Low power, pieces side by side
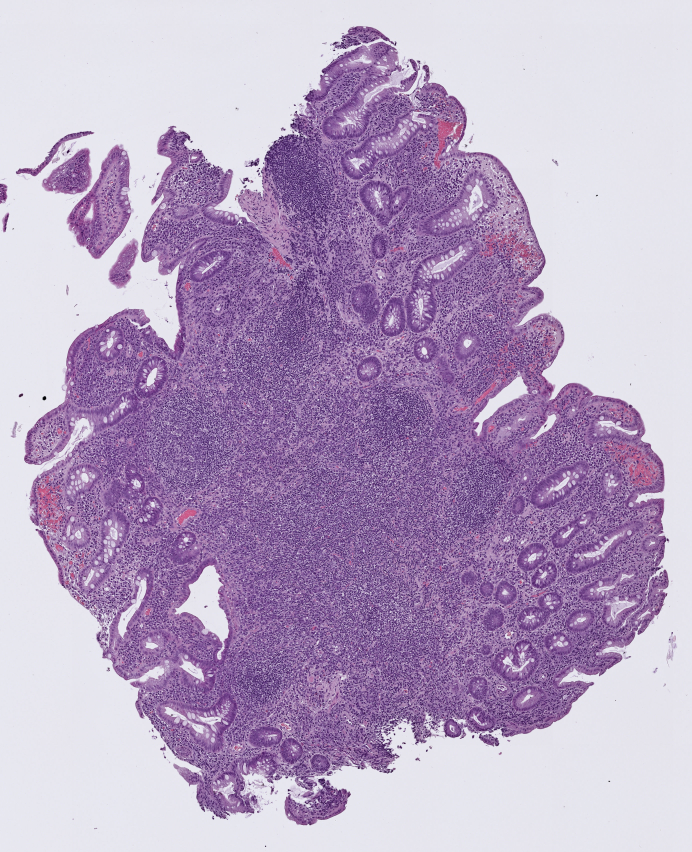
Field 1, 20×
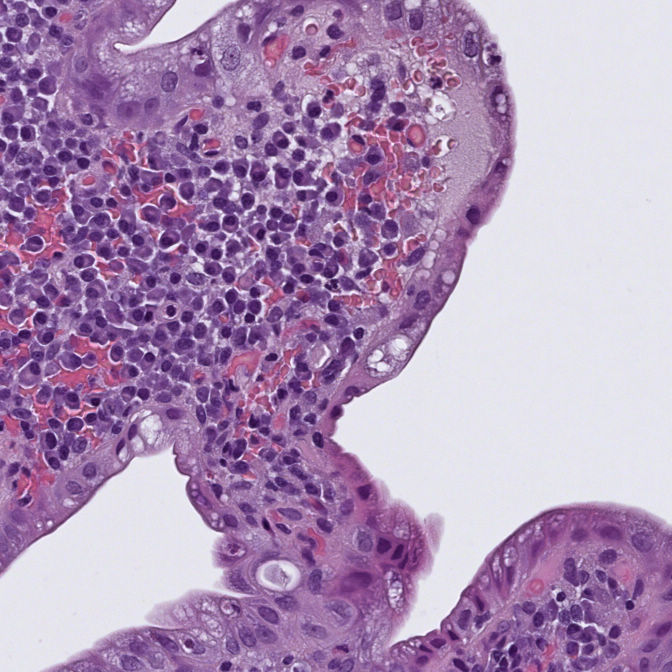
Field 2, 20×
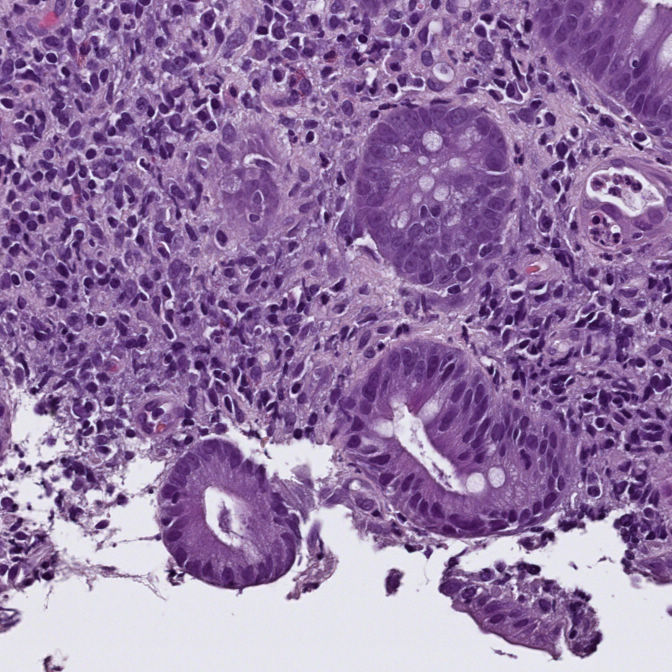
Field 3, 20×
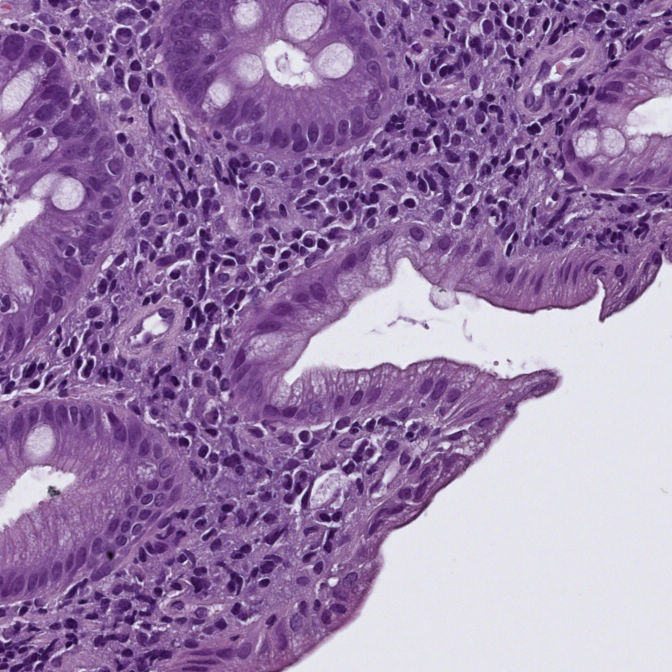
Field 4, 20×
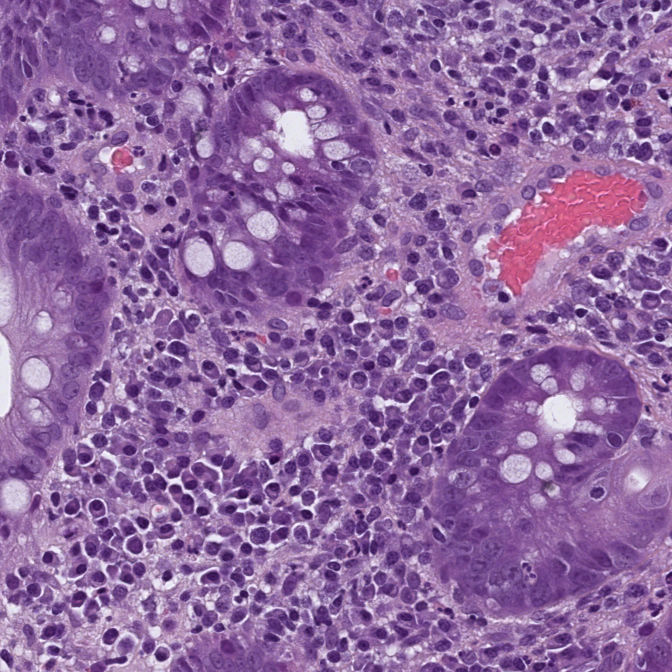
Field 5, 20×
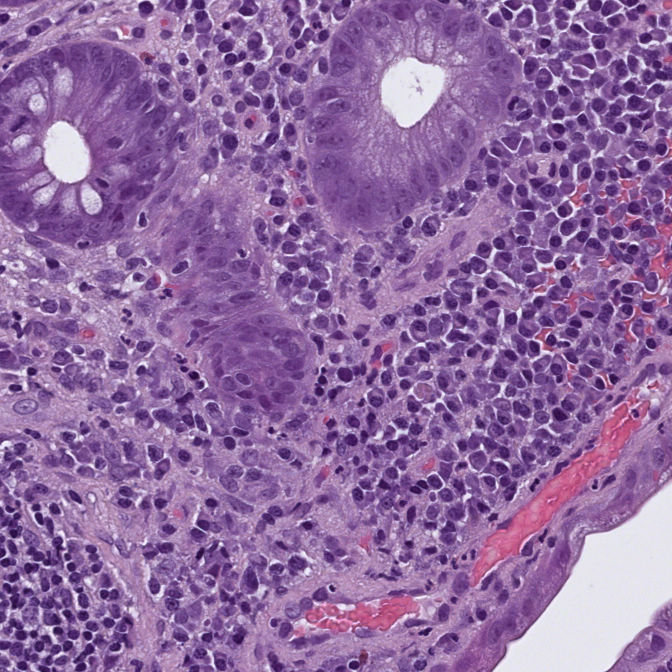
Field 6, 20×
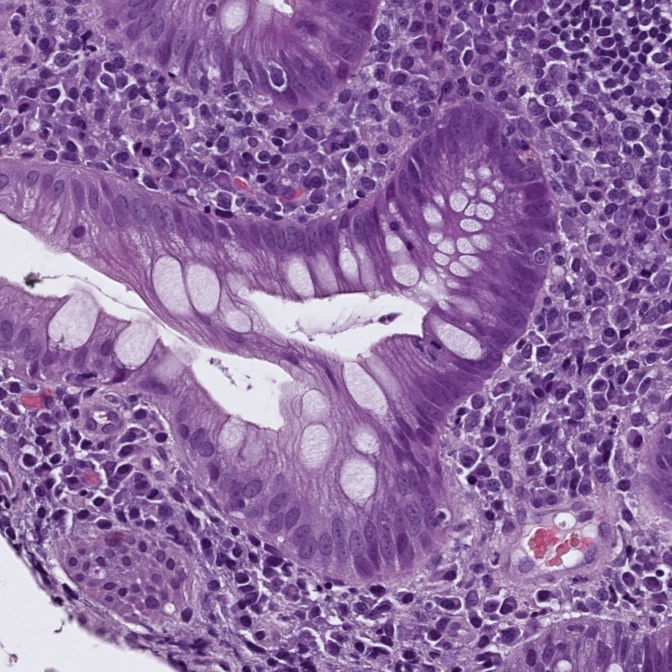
Colon biopsy, hematoxylin and eosin, low and high power.
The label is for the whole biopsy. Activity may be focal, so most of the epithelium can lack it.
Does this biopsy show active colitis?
Active colitis: neutrophils are present within the epithelium.